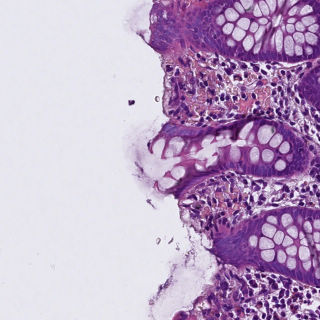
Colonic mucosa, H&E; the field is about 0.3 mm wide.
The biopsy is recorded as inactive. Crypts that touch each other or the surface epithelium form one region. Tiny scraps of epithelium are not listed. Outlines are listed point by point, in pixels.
Epithelium makes up about 50% of the tissue, in 4 regions, 3 cut by the border.
Epithelium:
310,154 303,140 287,125 258,114 207,127 170,122 149,144 151,151 161,147 159,157 162,160 173,161 156,183 159,193 181,198 196,184 225,172 283,180 301,175 307,169
149,44 165,57 209,53 280,64 319,57 319,0 208,0 187,10 156,2
303,78 300,83 300,91 304,98 311,105 319,110 319,65
213,240 214,254 234,267 273,272 319,287 319,209 286,206 263,211